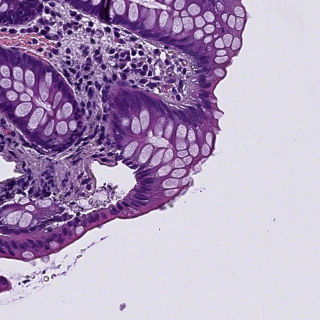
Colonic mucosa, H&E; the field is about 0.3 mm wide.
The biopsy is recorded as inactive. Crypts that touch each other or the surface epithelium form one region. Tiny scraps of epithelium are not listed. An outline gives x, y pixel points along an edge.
Epithelium:
0,46 0,111 32,142 56,154 64,152 81,138 85,114 73,91 44,60
243,0 62,0 179,51 190,62 189,88 175,106 142,90 117,91 109,104 109,130 119,160 134,174 131,191 113,205 79,216 51,197 23,195 0,207 0,259 27,263 48,258 94,229 160,209 184,192 190,174 215,147 220,126 215,90 243,45 248,19
0,26 17,27 28,23 40,10 39,0 0,0
Epithelium makes up about 60% of the tissue, in 3 regions, 3 cut by the border.